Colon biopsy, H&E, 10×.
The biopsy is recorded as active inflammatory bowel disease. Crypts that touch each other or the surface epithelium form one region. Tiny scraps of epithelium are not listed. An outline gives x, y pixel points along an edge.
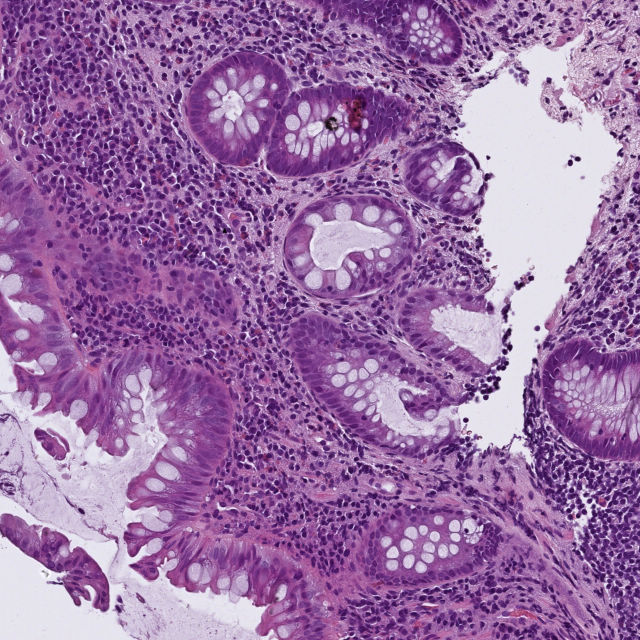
Epithelium makes up about 35% of the tissue, in 13 regions, 4 cut by the border.
Epithelium:
185,109 193,134 215,158 239,167 264,151 269,168 286,178 357,163 407,133 412,116 401,100 370,87 334,83 292,93 283,69 254,52 205,72
291,0 335,22 358,26 388,49 429,66 450,66 464,50 461,30 434,0
0,140 0,281 18,281 9,294 0,287 0,339 13,362 14,398 37,416 73,419 117,457 138,435 148,402 165,441 126,495 134,511 155,509 159,527 128,527 130,556 143,547 146,552 134,569 149,581 163,576 192,593 250,599 264,608 258,630 269,639 337,639 334,615 351,597 345,580 257,542 215,538 201,528 213,474 231,438 234,409 226,387 153,350 86,362 72,344 44,270 52,236 47,206
88,258 85,267 88,277 98,290 107,295 131,296 144,291 150,285 150,274 143,266 140,256 134,252 101,249
291,225 283,246 286,267 302,290 321,300 390,285 417,249 411,220 383,197 330,195; excluding 387,239 379,247 348,253 336,268 318,265 313,256 313,238 317,227 337,221 340,214 352,222 378,230
417,151 404,171 404,182 413,196 462,218 481,208 487,180 479,159 467,148 445,140
160,274 157,289 161,298 216,322 227,324 237,318 240,307 235,292 212,273 197,268 170,268
292,326 302,378 364,442 403,458 430,457 459,439 451,418 437,422 453,405 449,389 412,358 316,313; excluding 378,388 384,382 397,381 401,385 398,398 408,414 417,422 432,425 433,431 428,434 402,433 392,428 379,411
412,293 403,302 398,315 400,327 408,342 419,351 447,364 460,374 472,378 485,374 488,366 436,328 436,315 449,309 461,309 472,313 487,310 490,307 486,298 489,289 487,287 429,287
559,347 542,370 543,402 554,426 597,457 639,461 639,349 600,352 585,339
36,429 34,435 42,444 44,450 58,461 63,460 70,451 68,442 52,430
507,534 488,516 457,503 397,504 367,532 350,566 379,588 422,588 491,563
0,517 2,536 48,569 62,573 64,586 77,604 86,601 102,611 108,609 108,580 96,561 83,549 72,547 66,536 47,527 30,525 7,513